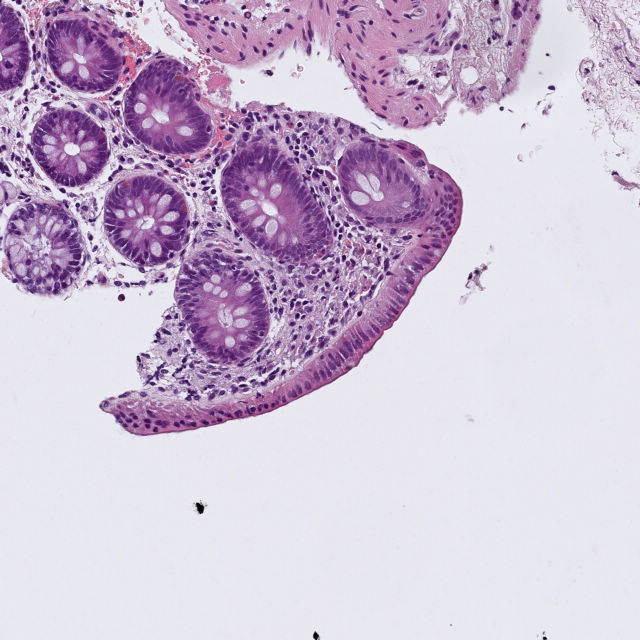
Colonic mucosa, H&E; the field is about 0.6 mm wide.
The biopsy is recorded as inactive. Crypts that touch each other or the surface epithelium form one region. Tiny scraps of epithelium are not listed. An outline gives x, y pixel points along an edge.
Epithelium makes up about 40% of the tissue, in 10 regions, 3 cut by the border.
Epithelium:
(0, 2) (0, 93) (23, 84) (31, 64) (31, 51) (19, 17) (12, 7)
(57, 109) (37, 123) (31, 150) (50, 180) (72, 189) (101, 174) (110, 156) (108, 141) (102, 129) (84, 113)
(52, 24) (46, 39) (48, 62) (63, 84) (77, 92) (94, 94) (105, 92) (118, 82) (123, 65) (119, 52) (86, 19) (64, 18)
(157, 60) (127, 91) (125, 123) (151, 149) (174, 156) (194, 154) (209, 144) (212, 118) (181, 64) (174, 58)
(35, 201) (12, 214) (3, 234) (0, 228) (0, 241) (4, 239) (10, 270) (27, 290) (56, 296) (79, 279) (86, 246) (77, 221) (68, 211) (47, 201)
(20, 185) (14, 184) (9, 180) (0, 181) (0, 208) (2, 206) (9, 206) (19, 200) (22, 191)
(139, 175) (122, 181) (110, 192) (104, 204) (103, 233) (123, 257) (142, 267) (154, 267) (171, 259) (184, 245) (189, 209) (182, 194) (152, 175)
(458, 185) (409, 141) (352, 144) (339, 168) (348, 207) (374, 227) (417, 232) (415, 245) (366, 312) (299, 372) (262, 392) (204, 408) (153, 409) (144, 403) (122, 403) (113, 411) (116, 422) (140, 437) (194, 431) (270, 413) (347, 374) (399, 319) (422, 280) (445, 255) (462, 220) (464, 200)
(202, 250) (183, 264) (174, 298) (195, 345) (209, 358) (231, 365) (249, 356) (267, 336) (268, 303) (249, 268) (222, 251)
(240, 152) (220, 184) (240, 232) (279, 261) (301, 264) (326, 255) (334, 242) (329, 219) (290, 158) (265, 143)